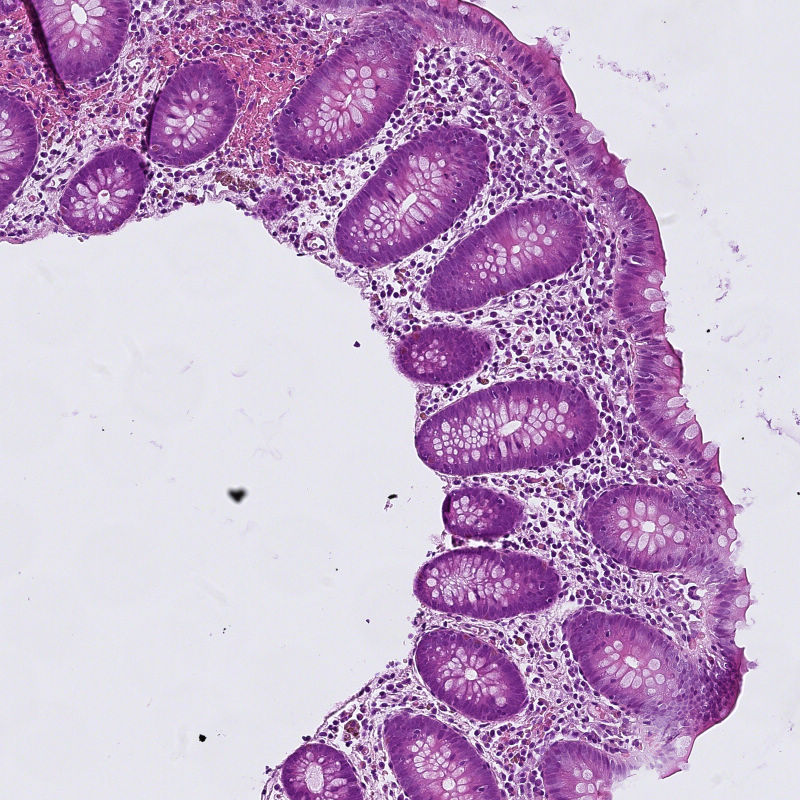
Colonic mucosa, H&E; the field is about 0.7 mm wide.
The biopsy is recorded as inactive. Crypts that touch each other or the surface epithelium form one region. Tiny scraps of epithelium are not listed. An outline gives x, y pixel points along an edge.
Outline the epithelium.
4,92 0,92 0,215 33,168 40,145 36,122 29,108
0,0 0,21 25,13 48,67 72,83 109,68 128,38 129,0
225,67 201,63 185,68 155,98 145,136 156,160 174,167 193,164 227,139 238,104 235,80
297,0 335,14 360,15 361,22 275,121 277,145 291,158 317,164 356,151 378,134 405,99 417,51 450,42 492,54 530,80 549,132 610,208 622,239 615,307 636,351 633,405 646,429 689,462 695,482 683,490 620,486 590,507 587,522 596,543 622,565 647,573 686,573 708,597 710,647 694,657 638,619 589,610 578,614 568,626 568,640 596,691 660,731 661,740 653,751 628,757 581,741 558,742 545,752 541,768 548,799 612,799 613,785 642,766 655,769 661,779 680,772 695,740 737,703 747,663 735,636 751,604 751,586 732,561 736,515 722,486 720,452 703,440 680,392 683,361 666,336 661,286 667,261 654,212 628,182 603,136 576,110 574,94 549,46 521,41 491,12 465,0
484,138 447,124 398,148 338,220 339,253 362,267 379,268 436,239 488,180
134,151 114,145 71,180 60,201 60,214 71,229 105,235 135,213 146,189 146,168
582,219 557,199 505,210 435,268 425,288 427,304 439,312 465,311 566,272 583,249
493,343 477,330 429,327 408,336 398,346 396,362 402,373 415,382 450,384 475,373 492,355
598,413 586,393 563,382 500,382 435,414 415,446 427,466 445,475 530,470 584,451 596,437
442,506 446,529 477,541 506,534 522,520 524,513 513,498 482,487 458,489 447,496
414,582 414,593 426,607 482,620 552,607 561,587 557,572 539,558 488,547 450,550 428,562
423,636 415,651 416,666 440,700 469,718 487,723 502,722 521,711 528,695 517,667 505,655 482,640 452,629 439,629
282,767 281,781 290,799 365,799 346,757 324,743 301,746
385,724 393,771 411,799 503,799 487,763 449,726 408,714
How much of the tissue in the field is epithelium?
About 50%.